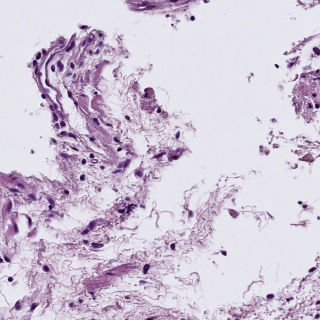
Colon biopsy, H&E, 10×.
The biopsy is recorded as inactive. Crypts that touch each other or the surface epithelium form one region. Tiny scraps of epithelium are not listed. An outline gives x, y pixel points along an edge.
There is no epithelium in this field.